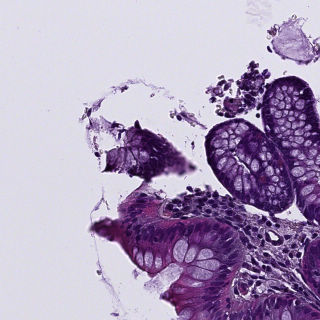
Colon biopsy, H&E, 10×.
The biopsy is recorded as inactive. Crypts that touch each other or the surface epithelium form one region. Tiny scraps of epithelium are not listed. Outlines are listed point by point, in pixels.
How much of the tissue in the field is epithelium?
About 55%.
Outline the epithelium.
288,76 266,88 264,128 244,118 215,126 205,139 207,161 237,200 274,214 295,206 319,224 317,104 306,82
107,155 110,168 142,181 105,235 149,278 178,269 166,295 181,319 319,319 319,311 290,296 237,299 233,281 245,254 234,231 211,219 166,220 160,215 151,182 183,163 170,143 134,128 125,144
313,243 304,254 304,258 302,262 302,275 309,287 319,297 319,241